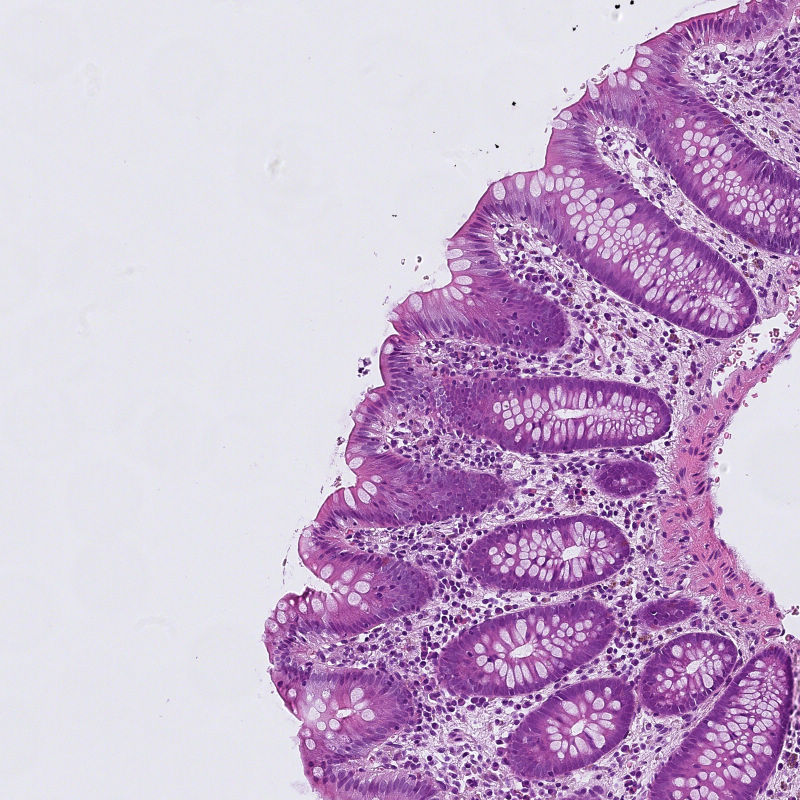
Colonic mucosa, H&E; the field is about 0.7 mm wide.
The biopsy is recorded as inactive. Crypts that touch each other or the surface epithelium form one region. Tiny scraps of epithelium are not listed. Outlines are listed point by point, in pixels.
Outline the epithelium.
(799, 0) (751, 0) (692, 17) (638, 45) (629, 67) (560, 113) (541, 169) (488, 188) (451, 240) (460, 253) (454, 261) (467, 266) (453, 269) (445, 286) (417, 291) (393, 310) (395, 332) (379, 355) (382, 384) (365, 393) (352, 416) (345, 452) (356, 482) (332, 494) (299, 539) (303, 563) (331, 591) (288, 594) (265, 628) (271, 678) (301, 722) (304, 772) (325, 799) (445, 799) (428, 778) (365, 769) (370, 753) (411, 718) (408, 687) (390, 674) (323, 668) (309, 657) (318, 639) (362, 634) (418, 611) (434, 593) (424, 571) (355, 550) (345, 532) (474, 515) (507, 490) (487, 473) (433, 468) (388, 449) (387, 428) (439, 402) (452, 425) (507, 450) (566, 454) (649, 444) (664, 436) (673, 418) (654, 390) (614, 380) (438, 380) (422, 368) (418, 348) (429, 339) (456, 338) (544, 354) (565, 342) (570, 326) (562, 310) (513, 279) (501, 262) (496, 233) (507, 222) (537, 229) (625, 300) (681, 328) (719, 340) (748, 329) (758, 302) (745, 279) (601, 157) (598, 133) (618, 127) (639, 135) (708, 218) (761, 250) (799, 258) (799, 177) (759, 149) (684, 75) (685, 62) (700, 47) (751, 46) (770, 38) (799, 10)
(596, 475) (599, 488) (619, 499) (627, 499) (649, 491) (657, 482) (654, 469) (640, 461) (618, 461) (608, 464)
(614, 618) (599, 602) (583, 600) (487, 620) (444, 650) (438, 677) (467, 696) (510, 698) (543, 689) (599, 655) (616, 630)
(631, 548) (616, 525) (596, 515) (575, 514) (499, 527) (473, 546) (466, 563) (489, 588) (566, 592) (610, 578) (623, 567)
(698, 607) (685, 597) (661, 599) (647, 604) (638, 613) (638, 618) (650, 628) (665, 628) (686, 620)
(732, 641) (713, 633) (689, 633) (667, 643) (640, 676) (644, 704) (663, 718) (696, 709) (736, 666) (739, 653)
(628, 684) (599, 678) (554, 694) (511, 737) (506, 761) (512, 771) (531, 780) (557, 779) (610, 753) (627, 736) (636, 713)
(783, 648) (772, 645) (747, 663) (657, 771) (648, 799) (756, 797) (792, 721) (794, 667)
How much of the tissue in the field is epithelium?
About 55%.